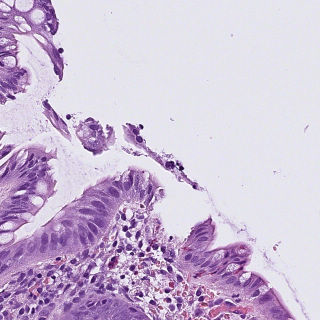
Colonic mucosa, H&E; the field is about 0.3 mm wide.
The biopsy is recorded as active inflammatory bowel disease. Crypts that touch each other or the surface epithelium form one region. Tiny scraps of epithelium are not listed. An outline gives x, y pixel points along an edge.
Epithelium makes up about 50% of the tissue, in 6 regions, 4 cut by the border.
Epithelium:
51,0 0,0 0,104 21,92 30,79 19,64 17,35 35,37 54,74 64,74 64,50 53,41 60,23
44,100 42,102 43,112 48,121 61,134 67,137 69,136 70,132 65,120 47,100
89,116 75,125 74,130 82,147 95,156 108,150 109,146 115,143 116,137 111,125 102,126 98,120
0,278 37,261 91,248 106,234 123,204 150,200 158,191 157,183 133,168 109,176 86,189 43,227 18,238 15,232 29,223 53,195 56,184 49,163 53,156 41,146 2,144 0,129 0,185 8,187 0,207
192,228 180,256 180,265 188,275 220,291 244,297 263,319 295,319 262,275 245,268 251,261 249,246 236,242 213,247 217,232 210,218
60,319 149,319 140,308 116,296 93,294 87,296 81,294 64,307